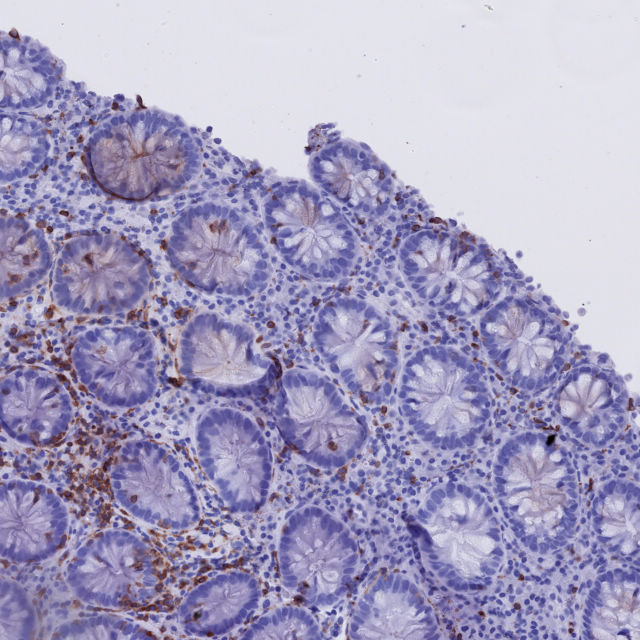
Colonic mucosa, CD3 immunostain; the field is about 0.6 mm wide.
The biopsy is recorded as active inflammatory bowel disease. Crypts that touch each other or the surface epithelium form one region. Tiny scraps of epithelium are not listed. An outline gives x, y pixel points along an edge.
Epithelium makes up about 55% of the tissue, in 30 regions, 11 cut by the border.
Epithelium:
(0, 112) (0, 183) (28, 176) (44, 158) (50, 144) (47, 132) (37, 123)
(0, 38) (0, 109) (34, 109) (55, 94) (61, 80) (57, 59) (48, 49) (11, 36)
(174, 116) (137, 110) (117, 115) (92, 136) (84, 163) (104, 194) (125, 203) (146, 202) (182, 190) (196, 177) (200, 151)
(18, 216) (0, 217) (0, 302) (28, 293) (52, 264) (52, 251) (43, 234)
(68, 243) (58, 260) (53, 287) (65, 309) (118, 314) (132, 309) (149, 289) (151, 263) (134, 242) (90, 231)
(183, 211) (172, 224) (167, 259) (185, 283) (208, 294) (248, 296) (266, 284) (269, 253) (243, 216) (215, 203)
(280, 187) (266, 202) (264, 215) (271, 239) (283, 258) (320, 281) (335, 281) (346, 274) (358, 252) (358, 241) (343, 213) (305, 185)
(313, 159) (310, 171) (314, 181) (350, 209) (370, 218) (389, 210) (394, 193) (390, 171) (368, 147) (336, 141)
(412, 237) (400, 251) (412, 290) (434, 308) (460, 317) (477, 316) (501, 282) (490, 248) (468, 233) (425, 230)
(0, 382) (0, 428) (19, 442) (53, 448) (67, 433) (72, 420) (67, 393) (55, 378) (32, 369)
(78, 338) (72, 346) (72, 361) (80, 380) (105, 405) (130, 409) (154, 397) (161, 357) (151, 337) (131, 327) (104, 327)
(185, 327) (179, 340) (179, 373) (190, 388) (230, 400) (264, 399) (274, 393) (275, 415) (288, 448) (324, 470) (347, 466) (363, 451) (369, 424) (329, 379) (308, 370) (283, 375) (257, 350) (252, 329) (216, 313) (198, 315)
(330, 301) (314, 326) (318, 351) (354, 396) (369, 406) (382, 404) (391, 394) (398, 370) (394, 326) (365, 301)
(424, 348) (402, 376) (399, 398) (407, 422) (437, 450) (475, 445) (491, 416) (491, 394) (479, 367) (454, 350)
(508, 297) (481, 320) (482, 343) (508, 382) (523, 390) (542, 391) (561, 372) (569, 337) (561, 321) (534, 301)
(584, 365) (570, 372) (554, 392) (553, 411) (576, 438) (594, 448) (604, 448) (629, 422) (630, 393) (615, 373)
(2, 484) (0, 555) (15, 563) (37, 563) (54, 556) (67, 542) (68, 512) (51, 489) (33, 482) (12, 480)
(127, 443) (112, 464) (115, 499) (149, 524) (167, 530) (192, 526) (200, 516) (199, 499) (177, 459) (153, 441)
(212, 410) (195, 430) (201, 464) (232, 511) (256, 513) (267, 506) (273, 481) (269, 445) (257, 425) (240, 412)
(309, 507) (292, 514) (281, 531) (280, 570) (288, 588) (316, 605) (329, 606) (354, 587) (359, 547) (341, 522)
(442, 486) (413, 519) (413, 536) (429, 565) (451, 588) (481, 592) (503, 561) (499, 520) (488, 501) (470, 487)
(527, 432) (501, 449) (494, 465) (494, 488) (516, 537) (535, 553) (547, 554) (573, 535) (579, 513) (578, 481) (564, 447) (548, 436)
(613, 480) (593, 500) (594, 530) (608, 551) (639, 566) (639, 486)
(0, 577) (0, 639) (35, 639) (39, 625) (36, 604) (24, 587)
(51, 639) (159, 639) (145, 628) (114, 615) (96, 615) (71, 621) (58, 629)
(90, 538) (68, 566) (68, 582) (80, 598) (131, 609) (147, 606) (161, 594) (161, 563) (143, 541) (121, 530)
(250, 572) (232, 571) (195, 589) (178, 610) (185, 629) (197, 636) (218, 636) (239, 625) (258, 606) (261, 586)
(322, 634) (307, 612) (286, 607) (263, 616) (243, 633) (241, 639) (322, 639)
(347, 630) (347, 639) (443, 639) (421, 592) (397, 574) (382, 576) (366, 588)
(639, 575) (615, 569) (598, 577) (582, 609) (583, 639) (639, 639)